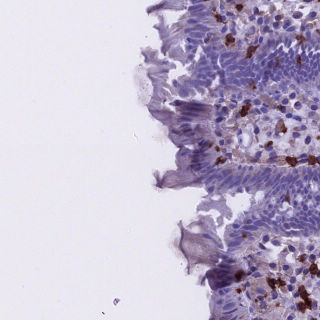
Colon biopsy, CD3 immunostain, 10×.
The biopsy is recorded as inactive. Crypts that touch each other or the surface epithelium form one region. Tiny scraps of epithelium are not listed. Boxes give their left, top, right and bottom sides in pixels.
Epithelium:
left=145, top=0, right=319, bottom=319
Epithelium makes up about 55% of the tissue, in 1 region, 1 cut by the border.